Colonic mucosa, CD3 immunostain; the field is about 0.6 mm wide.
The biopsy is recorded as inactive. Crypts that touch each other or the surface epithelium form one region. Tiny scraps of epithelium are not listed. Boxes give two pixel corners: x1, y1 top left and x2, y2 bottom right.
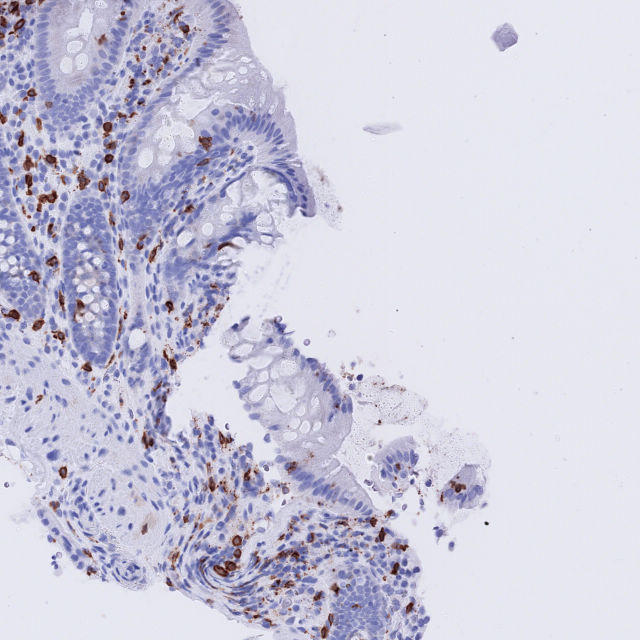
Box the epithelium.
x1=0 y1=123 x2=46 y2=322
x1=31 y1=0 x2=319 y2=303
x1=62 y1=196 x2=119 y2=364
x1=222 y1=315 x2=380 y2=527
x1=374 y1=437 x2=419 y2=486
x1=440 y1=468 x2=484 y2=509
x1=324 y1=566 x2=388 y2=639
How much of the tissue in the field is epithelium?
About 40%.